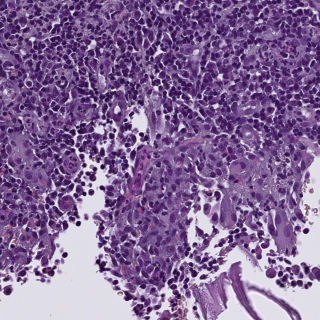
Colon biopsy, H&E, 10×.
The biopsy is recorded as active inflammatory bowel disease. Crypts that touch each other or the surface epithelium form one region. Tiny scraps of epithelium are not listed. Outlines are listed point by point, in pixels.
Epithelium:
(297, 136) (286, 142) (295, 162) (288, 193) (279, 208) (273, 207) (266, 214) (275, 244) (284, 252) (291, 251) (295, 242) (292, 224) (299, 218) (298, 203) (310, 160) (319, 158) (319, 145)
Epithelium makes up under 5% of the tissue, in 1 region, 1 cut by the border.